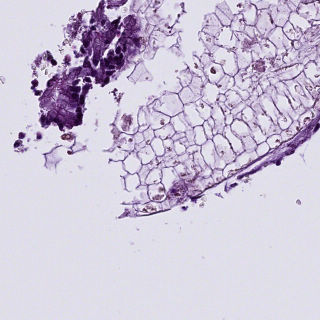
Colonic mucosa, H&E; the field is about 0.3 mm wide.
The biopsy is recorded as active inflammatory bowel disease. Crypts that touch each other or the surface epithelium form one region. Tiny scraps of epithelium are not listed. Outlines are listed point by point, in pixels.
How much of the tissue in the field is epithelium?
About 15%.
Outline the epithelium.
(127, 0) (100, 0) (91, 11) (90, 25) (82, 33) (80, 51) (73, 52) (75, 57) (84, 57) (83, 64) (55, 74) (39, 98) (42, 126) (56, 125) (62, 131) (78, 125) (93, 82) (106, 84) (140, 46) (141, 38) (137, 34) (141, 24) (137, 16) (129, 14) (121, 22) (120, 15) (111, 19) (105, 13) (106, 9) (117, 10)